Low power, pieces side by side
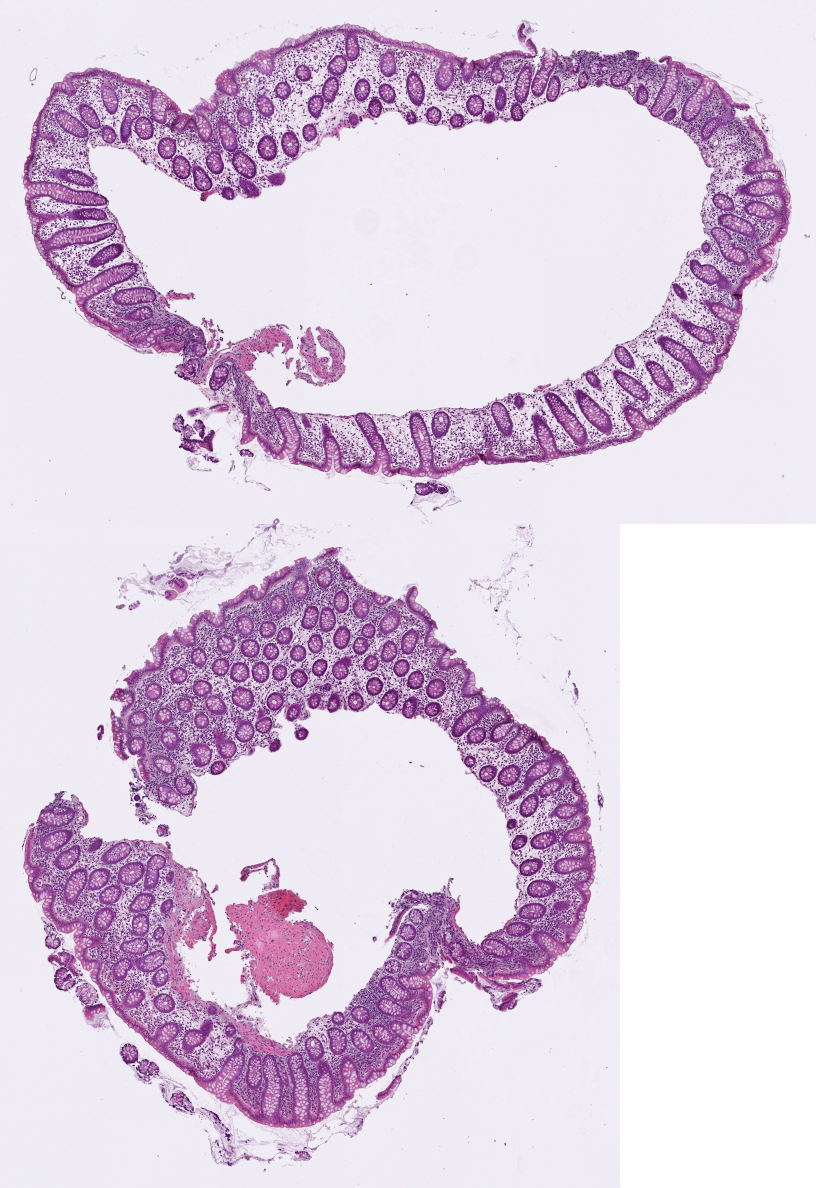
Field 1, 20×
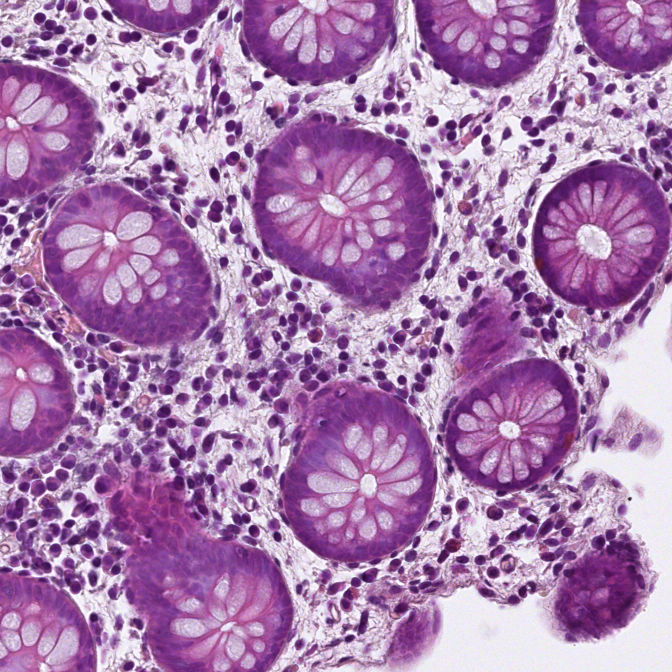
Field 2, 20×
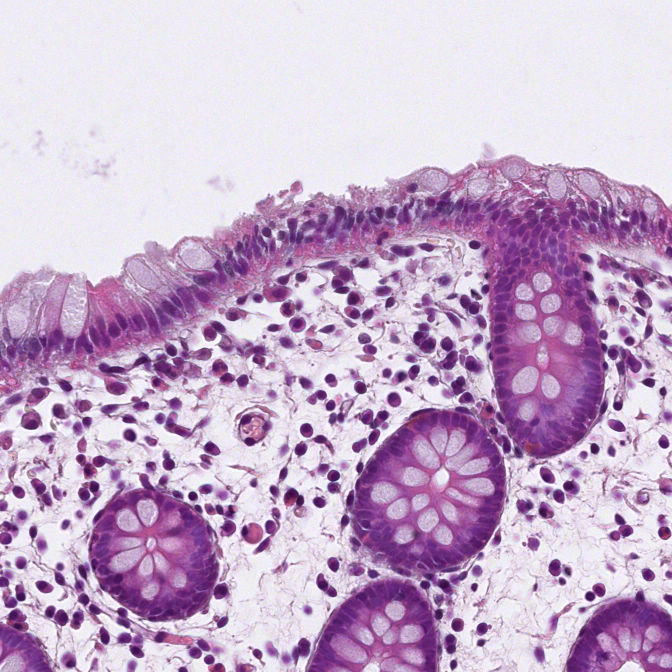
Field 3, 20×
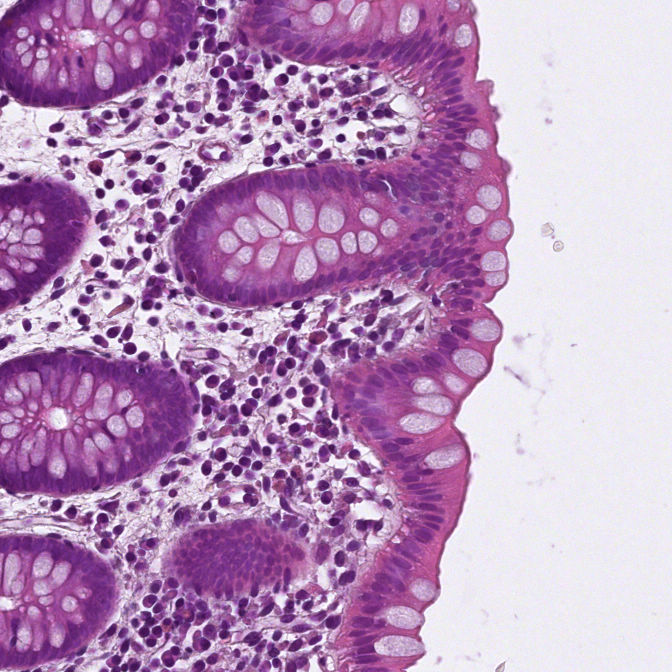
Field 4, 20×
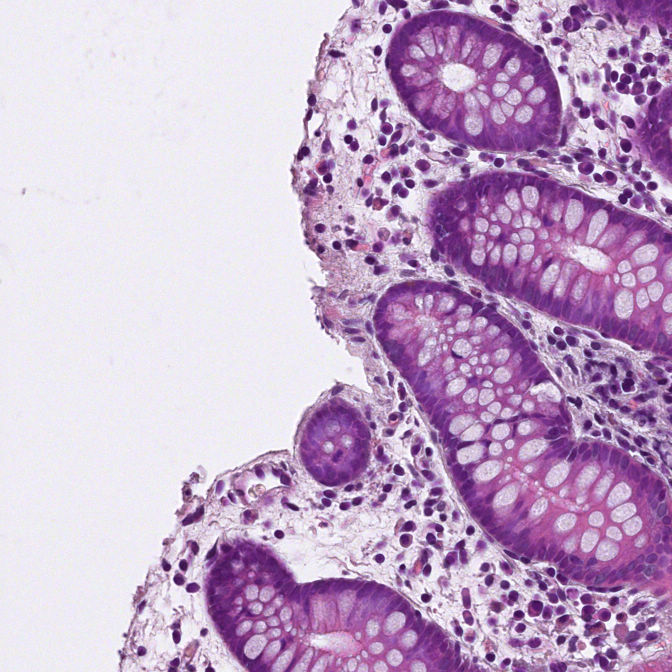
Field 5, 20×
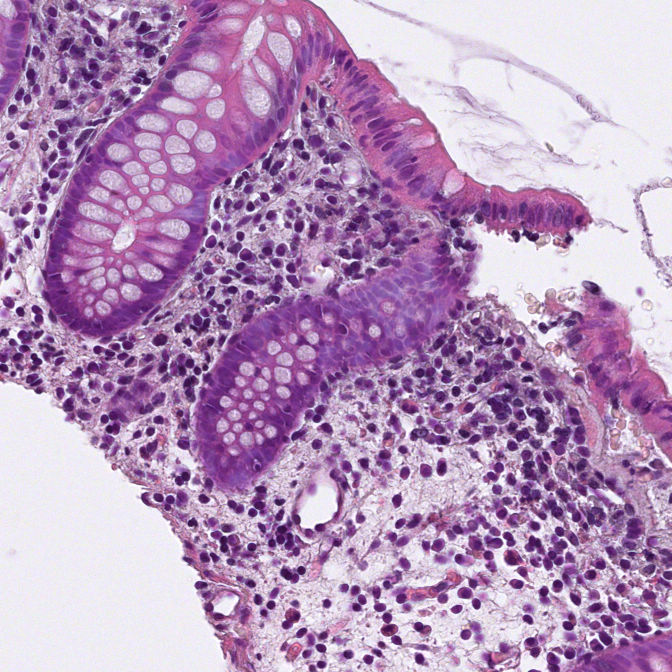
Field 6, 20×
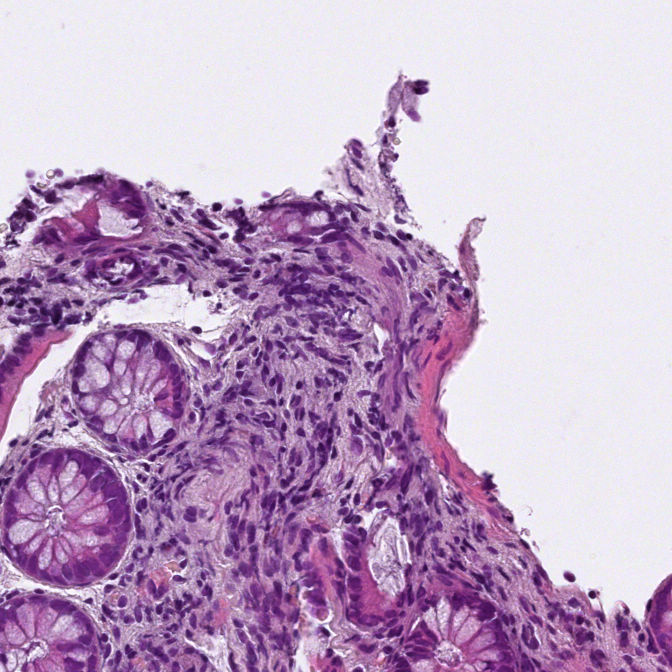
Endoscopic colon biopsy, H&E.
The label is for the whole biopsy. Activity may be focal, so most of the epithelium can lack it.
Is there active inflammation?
Inactive: the epithelium is free of neutrophils.